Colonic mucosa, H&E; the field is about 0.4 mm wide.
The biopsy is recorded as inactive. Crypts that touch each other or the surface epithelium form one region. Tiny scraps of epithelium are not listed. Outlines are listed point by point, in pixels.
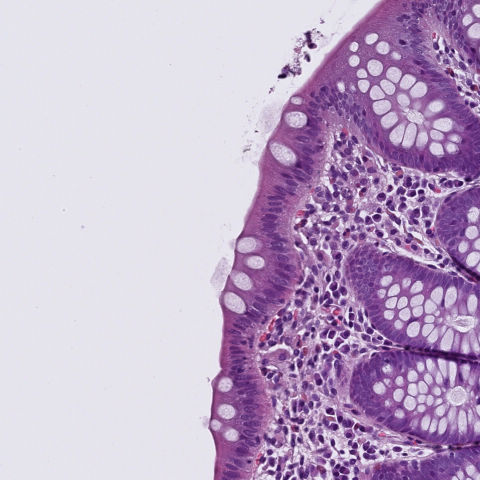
Epithelium:
479,0 383,0 285,105 219,298 220,371 208,422 214,479 251,479 272,414 257,341 300,276 293,219 322,174 331,134 356,135 385,159 427,174 479,173 479,117 432,47 440,34 479,74
479,187 446,200 435,224 469,282 370,244 345,261 344,276 373,326 403,347 354,369 351,400 388,430 462,447 382,462 369,479 479,479
Epithelium makes up about 60% of the tissue, in 2 regions, 2 cut by the border.